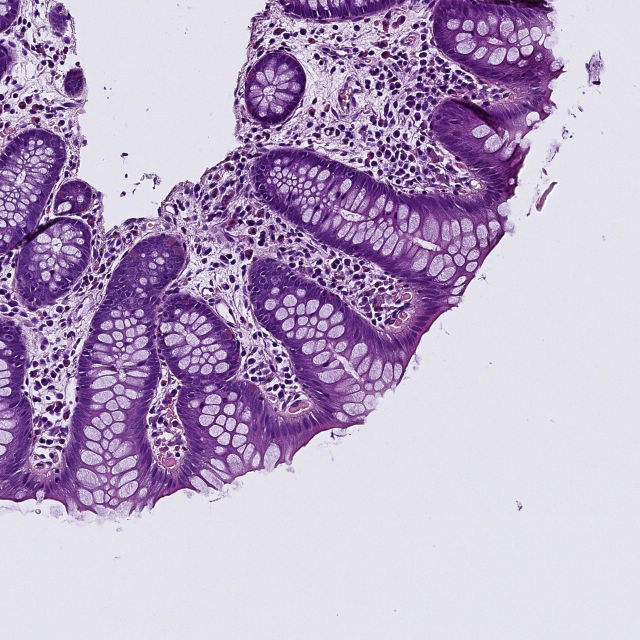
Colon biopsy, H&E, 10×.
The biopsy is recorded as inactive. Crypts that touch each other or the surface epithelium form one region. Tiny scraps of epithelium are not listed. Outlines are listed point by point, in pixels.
Epithelium:
550,0 443,0 433,13 439,50 511,93 486,107 451,98 432,117 438,141 477,181 471,192 403,194 299,148 274,149 252,167 273,211 412,289 406,322 377,330 277,260 255,261 253,314 288,351 310,403 285,413 237,377 239,342 207,304 184,292 158,310 187,256 177,239 152,236 120,262 77,361 70,442 52,470 32,464 25,337 0,319 0,501 136,510 195,493 198,481 213,488 260,471 271,452 283,464 322,432 364,425 367,398 400,381 422,337 461,301 506,233 523,140 552,112 562,71 546,46; excluding 158,347 181,384 177,412 183,424 186,446 174,468 163,468 155,461 148,435 147,415 161,374
21,0 0,0 0,34 16,19 20,10
58,4 48,14 48,20 53,34 58,38 61,38 72,17 65,11 64,7 61,4
79,69 73,69 67,73 64,88 66,92 70,95 77,94 83,88 84,77
280,51 268,53 259,60 244,84 246,109 252,119 265,126 286,121 303,100 307,89 302,65 294,57
278,2 288,14 295,17 321,22 342,22 378,14 400,4 403,0 278,0
30,129 0,155 0,256 21,248 17,292 26,306 41,308 64,296 88,266 92,235 81,216 94,194 81,180 66,183 55,198 55,216 39,223 67,152 56,134
Epithelium makes up about 55% of the tissue, in 7 regions, 4 cut by the border.